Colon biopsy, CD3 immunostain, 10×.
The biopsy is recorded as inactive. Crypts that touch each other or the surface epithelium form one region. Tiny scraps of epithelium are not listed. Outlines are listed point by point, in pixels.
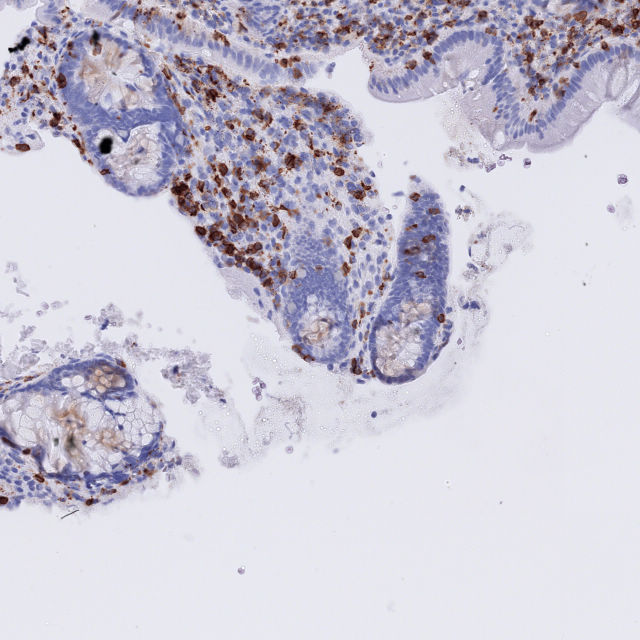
Epithelium:
0,0 0,11 6,5 17,10 25,10 40,1 43,4 35,10 35,21 38,24 53,26 62,23 66,18 63,0
85,32 61,55 61,99 104,179 130,197 155,196 189,142 178,100 143,48 104,29
90,0 95,12 121,26 126,21 131,22 133,32 147,40 192,49 199,55 208,52 211,60 228,64 264,84 301,83 311,79 320,69 318,63 306,58 272,59 236,46 220,35 208,33 187,21 179,13 140,6 126,0
280,4 271,0 259,0 246,4 241,9 241,13 248,26 260,32 276,24 282,14
368,78 368,93 387,103 447,93 460,128 475,130 498,153 563,148 606,102 617,104 619,114 639,130 639,47 629,42 605,42 559,83 551,100 537,108 529,105 513,73 505,40 489,28 455,31 402,68 377,70
531,0 532,3 541,11 552,17 583,16 589,12 602,7 607,0
308,220 295,233 293,276 281,316 291,348 302,360 332,366 353,346 352,307 332,231 323,221
431,189 409,199 393,287 368,337 372,370 386,385 412,381 424,372 447,309 449,224
121,363 70,362 2,392 1,441 48,479 89,486 127,480 156,452 162,432 127,430 123,406 139,396
Epithelium makes up about 40% of the tissue, in 9 regions, 6 cut by the border.